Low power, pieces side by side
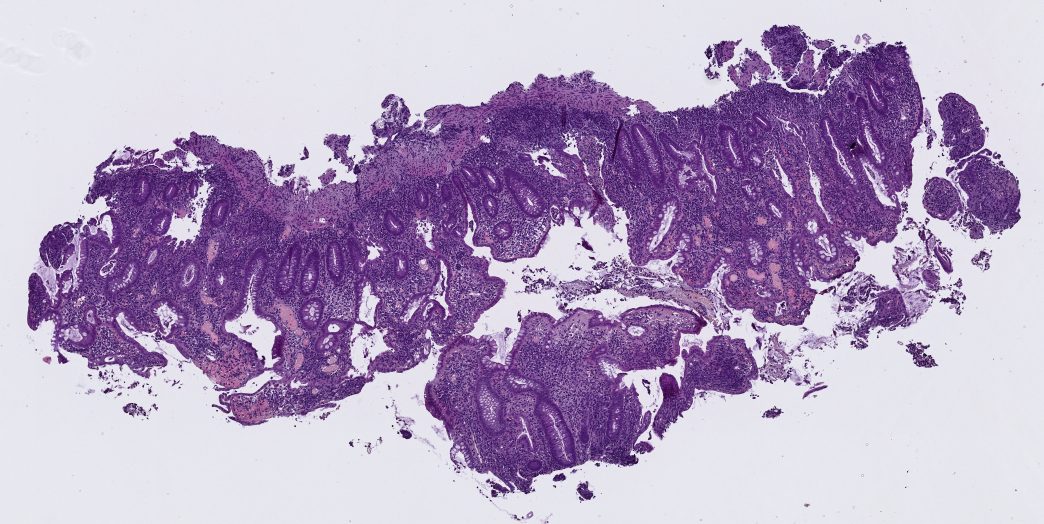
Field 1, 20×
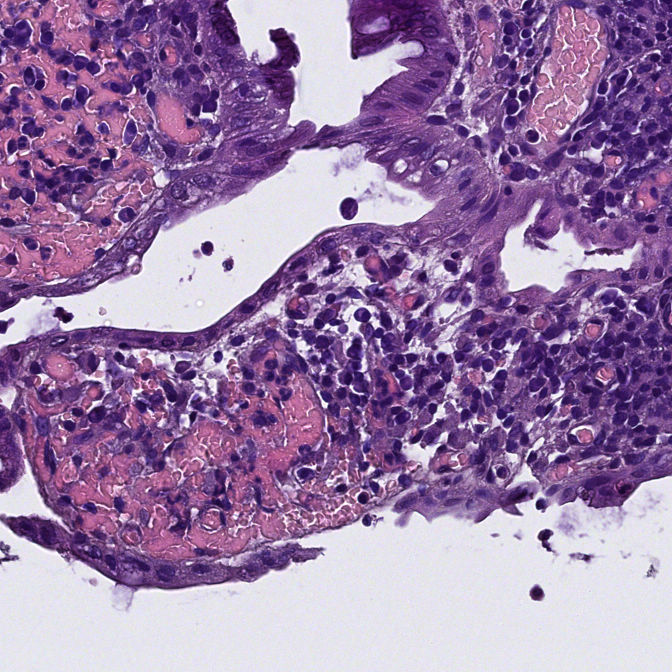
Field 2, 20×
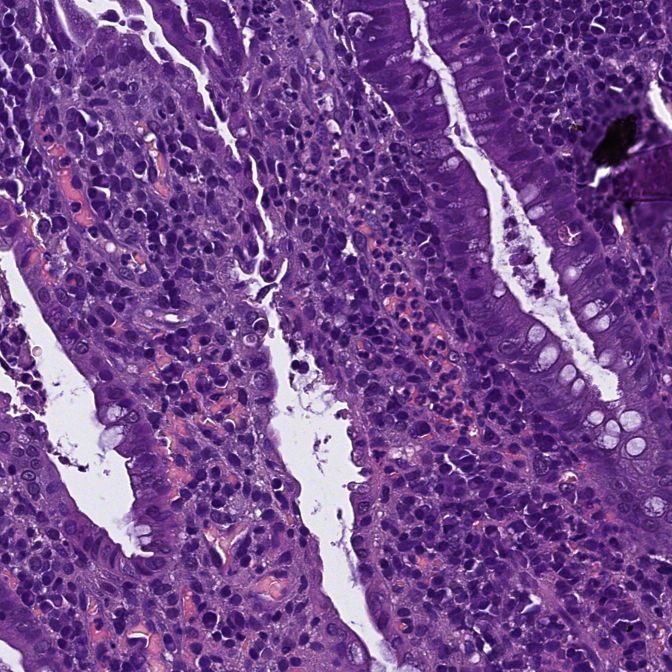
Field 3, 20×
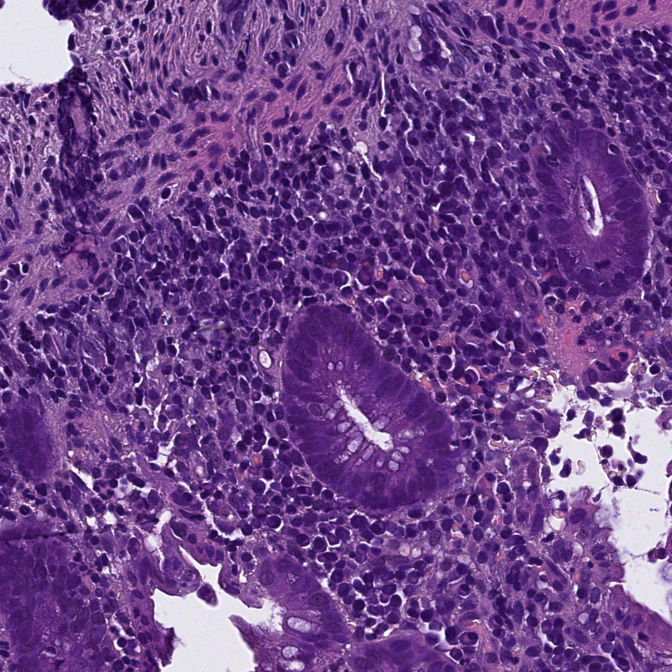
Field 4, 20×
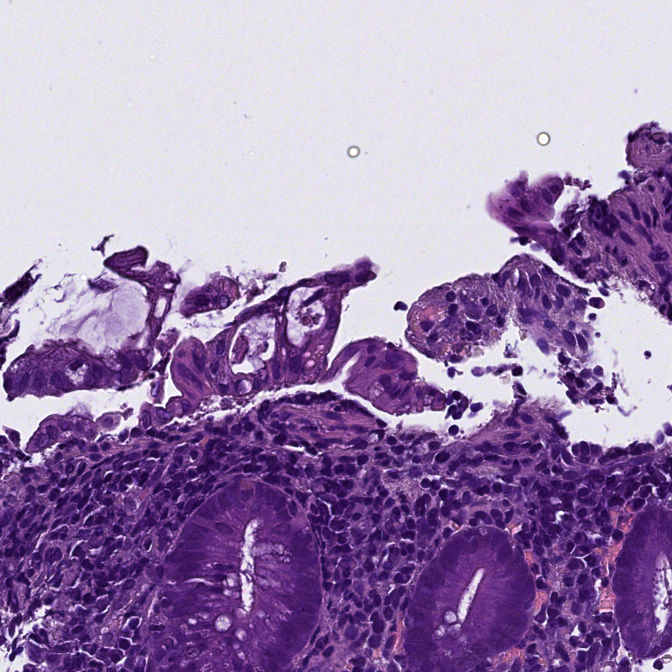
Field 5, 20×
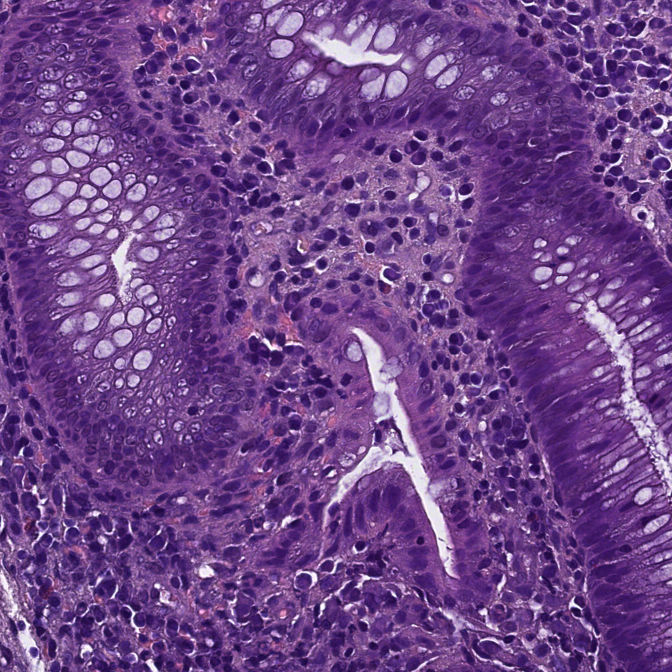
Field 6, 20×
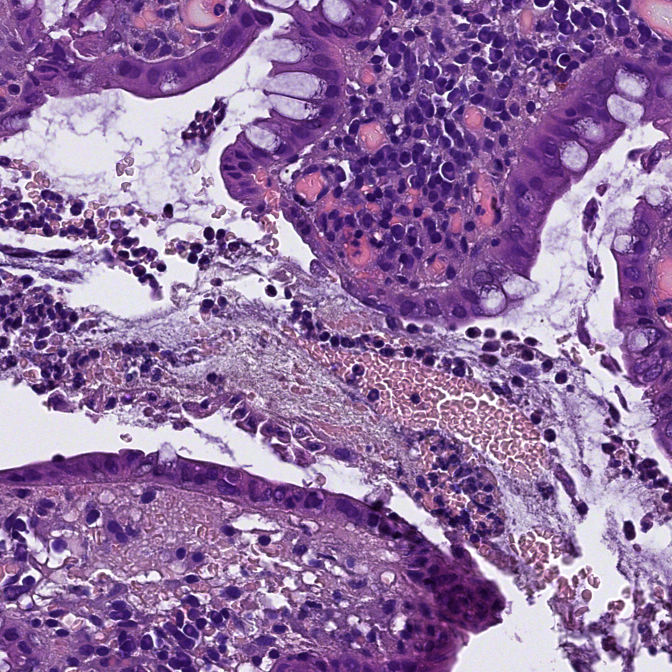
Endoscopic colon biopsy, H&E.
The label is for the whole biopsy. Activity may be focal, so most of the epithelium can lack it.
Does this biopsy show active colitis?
Inflammatory bowel disease, active.